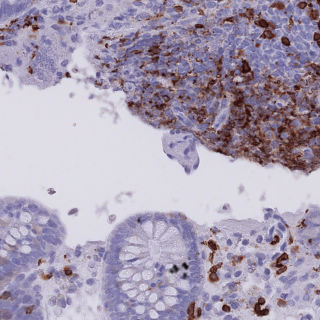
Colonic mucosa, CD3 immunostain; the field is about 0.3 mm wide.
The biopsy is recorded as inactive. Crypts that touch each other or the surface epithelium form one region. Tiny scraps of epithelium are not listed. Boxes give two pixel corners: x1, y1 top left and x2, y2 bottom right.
Epithelium makes up about 20% of the tissue, in 3 regions, 3 cut by the border.
Epithelium:
x1=0 y1=0 x2=41 y2=25
x1=0 y1=196 x2=67 y2=319
x1=101 y1=211 x2=207 y2=319